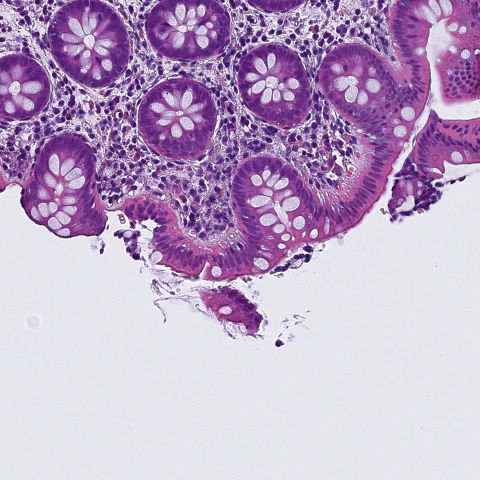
Colon biopsy, H&E, 10×.
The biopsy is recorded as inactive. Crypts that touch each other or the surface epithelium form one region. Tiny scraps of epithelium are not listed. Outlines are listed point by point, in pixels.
Epithelium makes up about 55% of the tissue, in 9 regions, 5 cut by the border.
Epithelium:
(8, 55) (0, 59) (0, 118) (24, 121) (45, 107) (51, 84) (32, 58) (23, 54)
(76, 0) (64, 6) (49, 27) (51, 50) (71, 78) (101, 88) (124, 72) (131, 54) (129, 37) (111, 7) (100, 0)
(479, 0) (398, 0) (389, 24) (400, 63) (396, 70) (359, 43) (343, 45) (324, 60) (320, 84) (356, 127) (364, 156) (357, 176) (338, 193) (321, 199) (291, 166) (260, 156) (234, 177) (237, 231) (223, 242) (204, 247) (187, 237) (170, 208) (148, 195) (124, 203) (120, 209) (130, 226) (114, 236) (139, 259) (135, 226) (149, 218) (157, 224) (148, 240) (151, 260) (199, 279) (228, 282) (263, 275) (301, 246) (347, 232) (373, 209) (391, 176) (387, 209) (393, 218) (429, 211) (441, 198) (446, 164) (479, 164) (479, 117) (444, 119) (431, 111) (395, 173) (394, 166) (432, 99) (432, 66) (446, 103) (479, 99); excluding (441, 22) (450, 41) (447, 48) (438, 54) (437, 59) (432, 66) (428, 59) (427, 47) (429, 44) (431, 30)
(172, 79) (157, 86) (142, 102) (139, 130) (144, 139) (163, 155) (189, 160) (208, 148) (217, 122) (217, 110) (210, 94) (200, 84) (189, 79)
(147, 17) (147, 36) (154, 49) (179, 61) (208, 58) (225, 46) (231, 33) (227, 12) (214, 0) (165, 0)
(270, 43) (243, 58) (238, 86) (252, 112) (270, 123) (290, 127) (299, 124) (309, 109) (310, 82) (293, 51)
(246, 0) (260, 9) (272, 13) (284, 13) (293, 10) (307, 0)
(62, 134) (41, 152) (21, 192) (21, 205) (33, 222) (59, 237) (99, 236) (107, 217) (95, 193) (96, 157) (83, 140)
(200, 295) (205, 306) (217, 320) (241, 325) (250, 336) (259, 331) (262, 317) (241, 292) (228, 286) (204, 287)